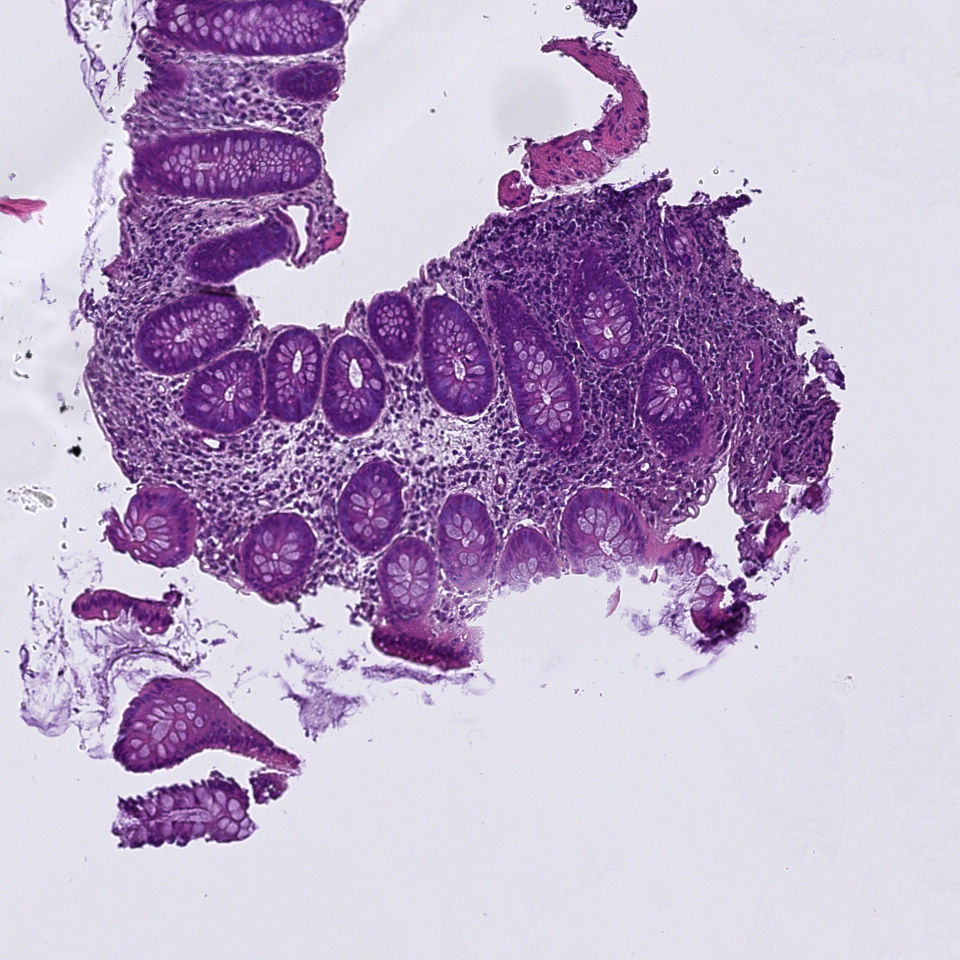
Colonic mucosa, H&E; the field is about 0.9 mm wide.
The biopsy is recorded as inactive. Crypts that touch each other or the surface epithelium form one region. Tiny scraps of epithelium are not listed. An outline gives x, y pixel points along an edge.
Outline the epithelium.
146,54 143,62 148,72 147,84 144,89 136,92 134,101 143,110 153,110 178,96 185,85 186,78 175,65 160,60 154,54
151,32 189,51 248,58 324,51 346,26 320,0 156,0
340,76 335,67 328,63 299,65 280,74 275,81 275,89 282,97 313,102 329,94 338,84
323,165 314,145 297,135 261,128 193,132 142,146 133,179 152,193 242,200 308,187
290,234 276,220 238,228 200,243 186,260 186,268 207,283 229,281 279,257 287,248
588,250 570,289 573,333 597,363 620,367 632,359 642,341 637,306 601,255
139,328 136,354 162,375 182,374 226,354 190,381 182,399 186,420 215,434 242,431 264,410 296,423 321,399 333,428 354,436 376,423 386,403 388,384 378,358 355,336 339,339 325,360 313,332 291,328 275,340 264,371 249,350 227,354 250,323 241,300 228,291 205,289 152,312
386,292 370,306 367,325 370,336 382,354 401,363 409,359 416,347 417,313 407,297 397,292
434,296 423,309 420,358 424,380 445,410 463,417 477,415 493,400 497,388 490,349 461,305 446,296
496,289 488,296 486,311 518,419 547,449 556,452 569,447 583,429 575,378 533,315 513,294
664,348 645,365 637,409 660,449 684,460 697,453 709,435 707,396 690,359 677,349
103,514 104,520 110,520 104,534 114,549 137,561 173,568 192,553 197,512 186,494 174,487 141,489 122,520 112,507
381,461 363,466 352,477 338,503 338,521 343,535 354,547 367,554 378,551 399,530 404,516 400,477 390,465
449,499 438,519 438,551 449,580 467,590 485,579 498,542 484,505 469,494
580,492 562,520 562,542 573,570 580,573 596,562 616,559 626,564 663,568 674,577 692,578 696,585 691,616 703,636 696,643 702,652 723,656 725,648 738,641 737,634 750,618 747,603 764,597 745,591 744,579 769,569 775,553 790,536 788,523 775,512 769,518 761,545 757,542 761,525 750,521 739,530 738,561 744,577 728,585 734,602 726,604 724,588 709,573 716,566 709,548 689,538 662,542 637,509 610,490 593,488
71,610 77,618 103,622 116,620 122,613 132,616 143,632 160,636 173,623 167,607 176,607 182,595 171,590 164,594 163,601 134,598 113,590 88,590 73,603
297,514 267,516 246,537 239,561 240,574 254,592 277,596 281,590 300,582 311,566 317,543 309,526
394,544 378,568 382,606 372,633 374,645 389,656 442,671 466,667 479,651 477,637 469,629 439,630 430,620 438,590 432,551 417,538
543,535 531,528 524,528 513,535 498,566 498,577 502,582 524,582 535,577 552,576 559,571 559,555
113,748 117,760 136,773 170,768 205,749 225,749 275,769 299,766 295,756 215,694 180,677 156,677 123,715
248,793 234,782 221,780 162,787 146,798 122,799 122,812 138,822 113,831 122,839 122,847 135,849 165,843 184,847 204,837 237,842 247,838 254,826
250,780 253,795 258,803 264,803 269,799 278,798 286,788 284,777 274,773 261,773
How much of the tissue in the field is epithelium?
About 40%.